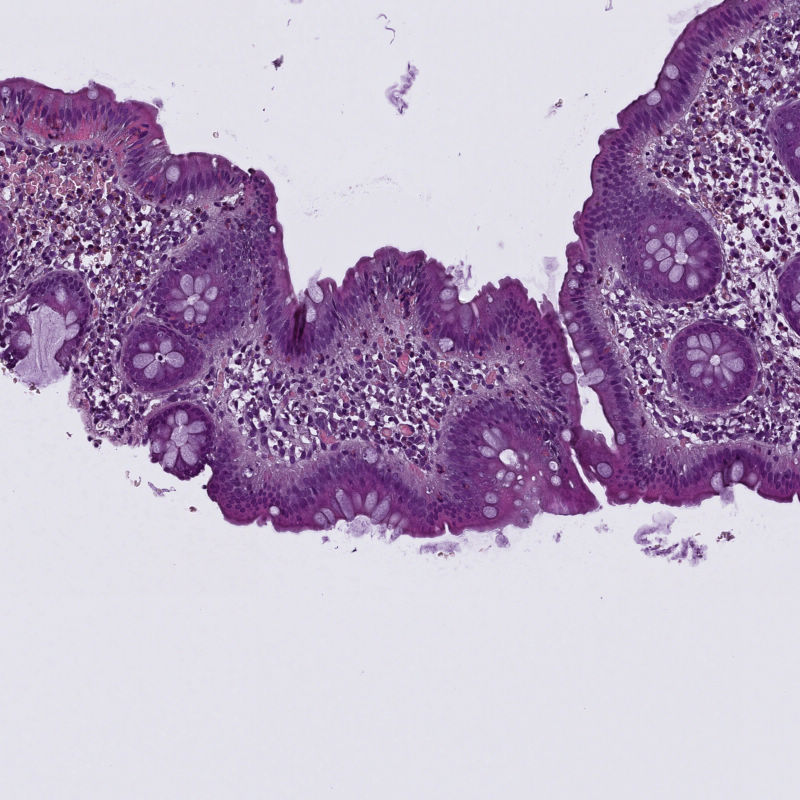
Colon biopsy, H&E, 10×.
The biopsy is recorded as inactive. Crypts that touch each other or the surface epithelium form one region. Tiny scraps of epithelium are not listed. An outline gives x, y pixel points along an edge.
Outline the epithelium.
799,501 799,451 705,446 656,430 601,307 609,267 658,303 697,299 719,282 717,235 646,169 644,153 685,114 711,63 794,0 726,0 697,16 654,86 600,138 557,308 540,305 515,280 463,301 438,262 391,247 364,257 339,284 326,278 297,294 278,198 264,173 215,154 172,154 155,109 118,100 99,84 65,92 22,77 0,81 0,122 55,142 105,142 125,183 149,201 187,208 242,195 156,279 157,320 139,324 123,349 122,369 139,390 163,393 194,380 216,344 253,330 269,358 305,369 388,317 445,356 505,362 526,381 522,403 483,393 457,406 431,478 371,443 349,443 299,467 264,466 195,404 154,412 142,435 152,460 182,480 208,467 207,490 229,522 298,533 366,517 400,536 482,533 539,514 590,512 597,500 577,463 619,505 691,506 736,485; excluding 568,336 571,338 578,354 586,381 597,395 605,419 613,431 611,438 612,444 610,446 606,444 605,438 602,435 586,430 581,424 582,406 576,385 576,375 571,365 567,349
799,102 780,108 770,124 775,148 799,185
1,207 0,207 0,279 5,265 5,259 8,253 8,238 10,234 9,223
78,275 70,271 52,272 6,307 6,324 0,336 1,359 5,366 10,368 30,354 35,345 33,318 45,310 61,319 65,335 55,357 63,373 69,371 72,359 82,347 93,313 90,293
700,321 673,341 667,367 678,400 699,413 719,413 750,394 758,365 753,348 740,332 715,321
799,256 785,268 779,280 781,309 790,327 799,337
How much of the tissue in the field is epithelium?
About 55%.